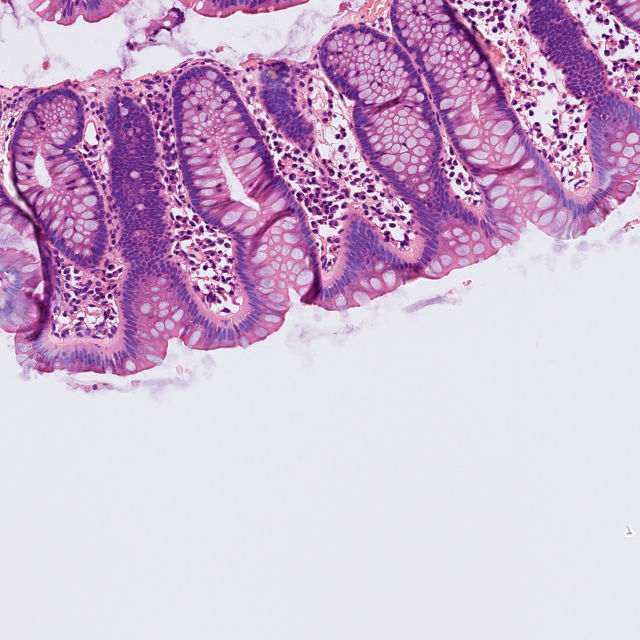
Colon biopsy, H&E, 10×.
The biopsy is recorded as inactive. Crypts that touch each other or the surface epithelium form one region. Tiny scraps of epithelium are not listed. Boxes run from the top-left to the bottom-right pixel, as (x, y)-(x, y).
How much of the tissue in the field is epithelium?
About 65%.
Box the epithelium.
(0, 0)-(639, 377)
(28, 0)-(132, 26)
(172, 0)-(311, 18)
(259, 61)-(317, 151)
(600, 0)-(639, 35)